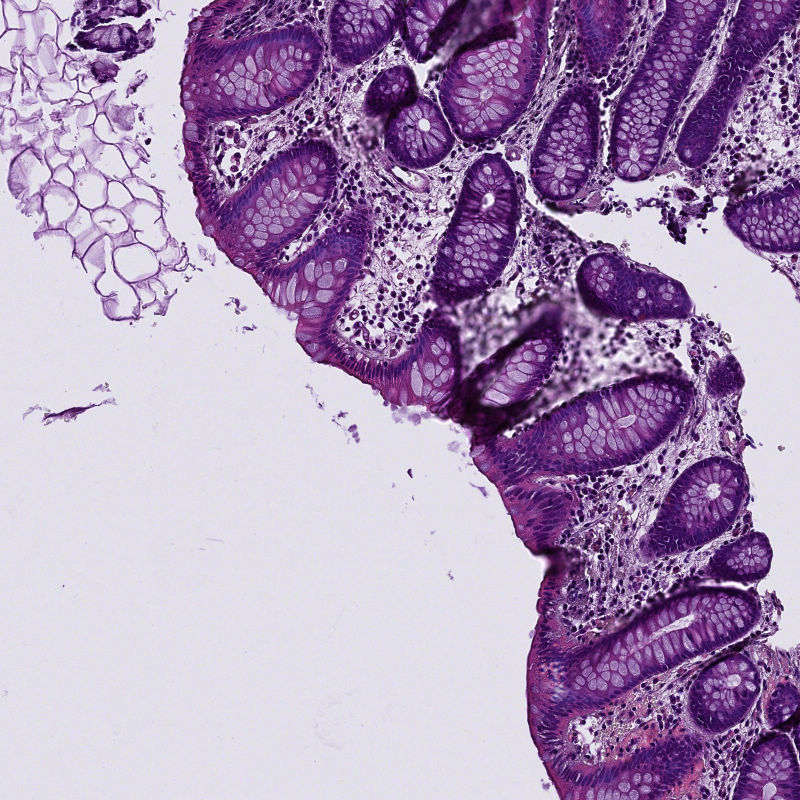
Colon biopsy, H&E, 10×.
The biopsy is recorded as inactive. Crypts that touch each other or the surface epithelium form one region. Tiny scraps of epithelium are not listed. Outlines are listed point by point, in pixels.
Epithelium:
83,1 86,18 76,39 80,46 105,54 121,53 123,59 134,57 153,46 154,39 150,34 154,27 150,19 137,30 128,22 115,21 117,18 140,18 146,11 141,0
86,65 94,75 94,78 101,84 105,82 114,82 114,78 119,69 118,66 113,63 108,64 99,60 92,63 89,62
215,0 189,24 180,80 183,168 203,231 275,306 295,316 296,340 312,360 357,378 393,405 423,407 469,434 475,466 497,489 519,538 545,562 527,660 527,722 560,799 665,799 682,791 703,760 698,735 669,735 624,759 587,764 570,749 569,728 653,676 743,637 758,623 761,606 753,594 735,587 692,586 580,644 569,638 560,623 570,570 561,533 572,502 540,479 593,474 641,460 687,416 695,395 692,383 677,370 642,373 582,393 525,432 508,434 559,358 563,314 553,308 518,326 515,337 463,382 464,351 455,323 461,317 459,306 485,294 502,275 515,251 521,216 515,174 501,156 491,154 466,172 437,249 431,318 396,359 357,348 340,332 338,319 363,268 374,226 371,212 358,206 296,259 279,260 334,192 339,161 332,145 324,140 293,145 235,193 224,188 210,163 214,128 293,103 316,78 323,46 313,30 294,25 226,40 222,26 254,0
331,49 340,64 352,67 398,37 411,57 426,62 447,44 471,0 336,0 328,23
555,0 493,0 487,27 450,58 439,103 420,91 405,65 378,76 367,91 364,113 381,125 391,155 422,170 443,160 457,139 479,144 507,131 534,96
584,84 561,98 545,122 530,158 529,173 535,191 556,204 575,200 583,193 599,159 600,98
570,0 581,55 593,68 605,64 615,55 632,25 630,0
728,0 666,0 644,57 614,108 609,160 620,179 634,184 657,170
799,0 741,0 709,90 680,133 682,163 695,168 711,157 753,72 799,23
577,271 577,287 583,303 607,319 631,323 679,320 692,306 682,283 664,274 631,268 614,253 589,256
799,178 772,192 748,196 729,205 724,212 729,229 756,250 777,255 799,253
730,360 720,364 710,375 709,386 720,396 734,393 745,382 740,366
744,469 725,456 690,466 670,488 641,541 643,556 651,561 674,556 725,533 743,506 748,489
769,540 760,532 744,535 720,549 707,566 706,573 715,580 752,584 765,578 774,556
746,655 725,653 712,660 695,679 688,698 688,714 700,730 720,733 742,721 752,708 762,678 753,660
788,680 769,696 765,715 793,739 769,733 744,755 732,799 799,799 799,690
Epithelium makes up about 50% of the tissue, in 16 regions, 9 cut by the border.